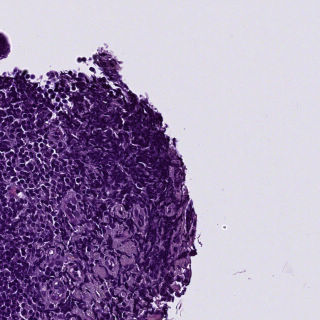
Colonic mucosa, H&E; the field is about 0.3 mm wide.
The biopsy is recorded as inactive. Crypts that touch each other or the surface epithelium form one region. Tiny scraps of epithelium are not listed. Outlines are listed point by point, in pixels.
There is no epithelium in this field.